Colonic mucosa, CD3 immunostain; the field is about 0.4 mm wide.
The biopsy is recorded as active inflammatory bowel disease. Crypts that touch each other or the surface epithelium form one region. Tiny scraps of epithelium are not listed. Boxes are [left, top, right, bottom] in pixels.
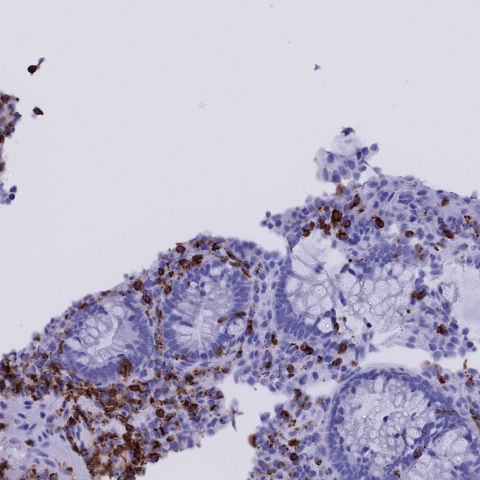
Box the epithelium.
[272, 222, 479, 345]
[58, 286, 154, 384]
[160, 259, 253, 364]
[324, 366, 479, 479]
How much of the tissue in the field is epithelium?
About 40%.